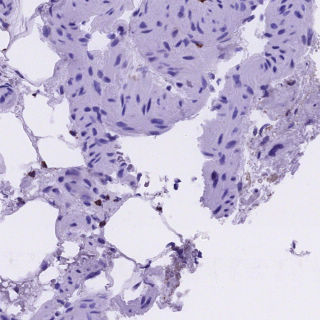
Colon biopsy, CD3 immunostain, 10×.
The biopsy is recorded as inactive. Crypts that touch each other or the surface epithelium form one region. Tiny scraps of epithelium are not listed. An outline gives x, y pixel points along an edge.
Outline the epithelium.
There is no epithelium in this field.